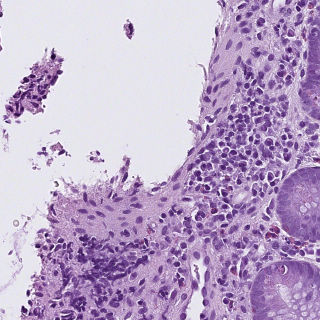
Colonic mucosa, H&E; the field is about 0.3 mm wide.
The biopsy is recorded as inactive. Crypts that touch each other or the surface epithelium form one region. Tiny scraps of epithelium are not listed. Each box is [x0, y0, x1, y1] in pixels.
Epithelium makes up about 10% of the tissue, in 3 regions, 3 cut by the border.
Epithelium:
[299, 12, 319, 121]
[276, 167, 319, 243]
[250, 260, 319, 319]